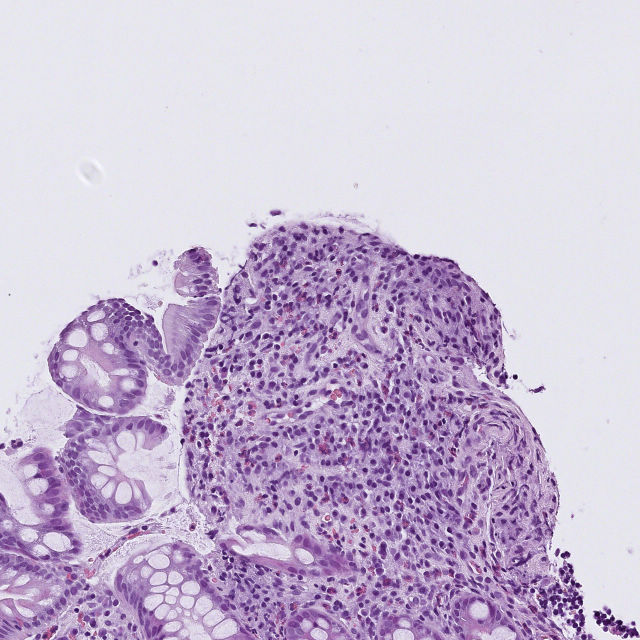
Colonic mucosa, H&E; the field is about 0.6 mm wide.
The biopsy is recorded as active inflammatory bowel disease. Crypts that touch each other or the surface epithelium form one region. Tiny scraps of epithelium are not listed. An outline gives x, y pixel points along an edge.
Epithelium:
204,249 190,248 173,263 174,290 187,300 170,304 159,328 152,316 121,299 101,301 63,330 48,357 56,385 79,408 54,457 37,446 16,463 37,521 22,523 0,492 0,592 6,595 0,599 0,639 30,637 87,585 90,570 71,521 72,500 94,524 128,523 150,507 142,481 118,467 125,452 118,437 129,433 149,451 168,437 162,423 128,413 148,390 140,352 159,380 182,384 217,321 219,277
117,571 117,595 147,639 191,639 184,634 187,620 199,624 212,639 258,639 214,588 209,571 188,543 160,543 134,555
216,541 217,546 238,560 274,568 294,578 316,580 350,575 359,567 348,549 292,524 239,527 234,537; excluding 233,547 239,546 241,548 245,548 248,545 255,543 264,543 269,545 283,545 289,549 291,555 286,560 274,558 267,555 261,555 258,553 254,553 251,555 244,555 237,552
286,628 287,639 355,639 341,622 317,609 299,612
379,629 379,639 446,639 430,625 406,614 388,616
452,607 452,628 458,639 482,639 483,634 492,636 497,629 513,634 512,639 523,639 513,622 488,598 466,594
Epithelium makes up about 25% of the tissue, in 6 regions, 5 cut by the border.